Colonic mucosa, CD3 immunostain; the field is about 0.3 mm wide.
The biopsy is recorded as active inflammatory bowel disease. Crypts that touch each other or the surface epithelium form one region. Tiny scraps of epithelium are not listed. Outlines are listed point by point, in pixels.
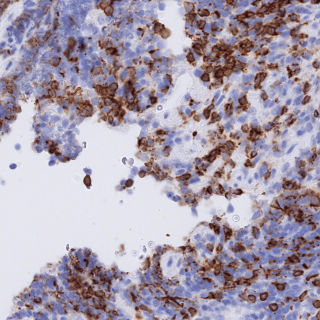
There is no epithelium in this field.